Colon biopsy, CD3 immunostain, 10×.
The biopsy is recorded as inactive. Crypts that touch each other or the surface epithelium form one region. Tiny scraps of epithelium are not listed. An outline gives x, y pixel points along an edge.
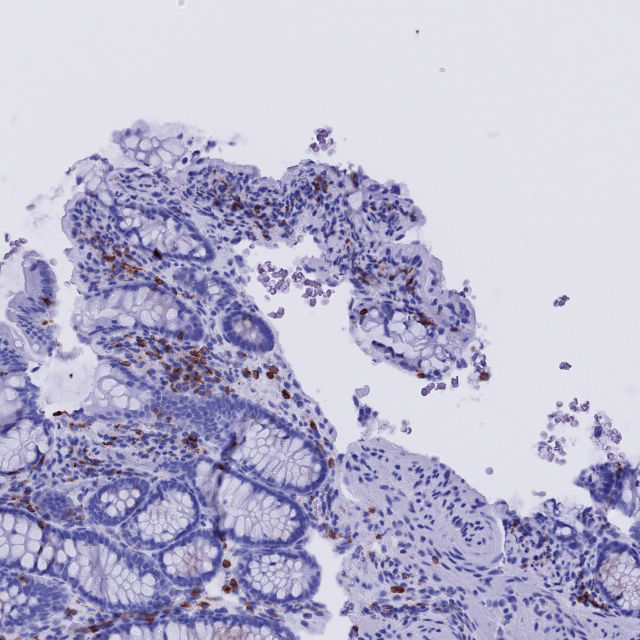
Epithelium:
(112, 134) (112, 141) (119, 147) (124, 158) (150, 169) (158, 176) (165, 176) (173, 171) (188, 151) (184, 142) (178, 137) (161, 139) (153, 136) (151, 128) (143, 120) (139, 120) (131, 128) (116, 130)
(28, 251) (21, 263) (24, 288) (9, 303) (6, 316) (22, 330) (35, 353) (50, 356) (60, 347) (54, 322) (57, 279) (48, 262) (37, 252)
(77, 176) (76, 183) (108, 212) (115, 231) (143, 253) (200, 265) (215, 258) (210, 241) (192, 221) (166, 208) (118, 196) (109, 181) (114, 168) (106, 158) (101, 161) (105, 165) (101, 176) (93, 170)
(2, 323) (0, 393) (5, 394) (5, 403) (14, 410) (0, 415) (0, 443) (11, 432) (17, 432) (21, 447) (13, 451) (6, 469) (0, 466) (0, 477) (15, 477) (33, 472) (44, 463) (54, 448) (55, 435) (38, 403) (38, 388) (28, 373) (32, 359) (22, 339) (15, 339) (11, 328)
(86, 293) (82, 298) (86, 311) (94, 305) (103, 310) (113, 294) (119, 299) (114, 306) (118, 314) (94, 319) (81, 312) (71, 318) (78, 340) (94, 346) (97, 362) (108, 365) (111, 372) (97, 382) (105, 397) (84, 407) (84, 417) (92, 422) (157, 419) (186, 425) (220, 451) (220, 459) (202, 456) (188, 461) (183, 469) (191, 486) (176, 479) (151, 483) (126, 476) (113, 479) (90, 498) (87, 511) (95, 521) (117, 528) (128, 543) (156, 552) (155, 561) (120, 548) (102, 534) (56, 528) (25, 509) (0, 507) (0, 568) (22, 573) (0, 573) (0, 632) (44, 622) (67, 610) (65, 591) (28, 576) (34, 573) (64, 581) (121, 621) (91, 639) (110, 639) (114, 634) (132, 639) (133, 627) (153, 637) (170, 623) (185, 626) (188, 639) (201, 639) (196, 630) (199, 623) (212, 628) (211, 639) (299, 639) (289, 627) (260, 615) (160, 612) (171, 603) (176, 586) (200, 587) (216, 576) (227, 541) (248, 549) (238, 577) (259, 601) (285, 605) (316, 594) (321, 565) (305, 551) (287, 549) (305, 535) (308, 516) (275, 489) (297, 494) (318, 489) (328, 474) (325, 452) (259, 403) (237, 396) (177, 395) (137, 375) (109, 350) (105, 342) (109, 336) (139, 332) (201, 343) (205, 337) (201, 318) (174, 289) (148, 281); excluding (169, 497) (182, 506) (183, 516) (188, 522) (184, 528) (176, 530) (167, 520) (169, 511) (163, 505) (163, 502); excluding (227, 476) (232, 479) (236, 478) (242, 483) (247, 483) (250, 486) (249, 494) (240, 505) (241, 509) (246, 510) (248, 513) (246, 515) (236, 516) (233, 523) (228, 528) (225, 527) (225, 520) (228, 513) (219, 501) (219, 491); excluding (268, 430) (268, 436) (265, 438) (259, 438) (256, 441) (256, 446) (251, 450) (249, 456) (245, 457) (242, 450) (246, 443) (246, 432) (255, 425) (260, 425) (264, 429)
(179, 275) (180, 281) (192, 292) (226, 312) (221, 325) (229, 343) (255, 355) (263, 355) (273, 349) (276, 336) (269, 323) (236, 302) (237, 292) (226, 279) (217, 274) (198, 276) (182, 272)
(350, 314) (349, 322) (353, 329) (360, 325) (369, 332) (382, 325) (384, 335) (395, 342) (420, 346) (419, 355) (415, 358) (397, 353) (392, 347) (377, 341) (370, 346) (372, 354) (389, 359) (398, 367) (427, 380) (448, 374) (462, 353) (463, 341) (458, 332) (410, 306) (391, 301) (373, 301) (359, 305)
(38, 498) (37, 507) (48, 518) (59, 524) (67, 523) (72, 519) (75, 505) (66, 494) (57, 491) (46, 491)
(575, 479) (575, 484) (593, 499) (625, 516) (635, 516) (639, 511) (639, 464) (634, 468) (627, 460) (599, 462) (584, 469)
(606, 544) (598, 552) (594, 569) (600, 591) (621, 614) (639, 618) (639, 555) (626, 543)
Epithelium makes up about 35% of the tissue, in 10 regions, 4 cut by the border.